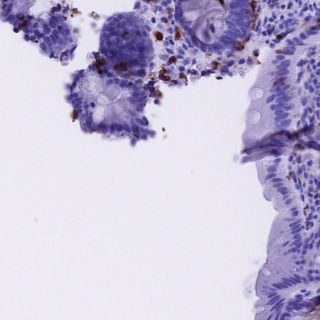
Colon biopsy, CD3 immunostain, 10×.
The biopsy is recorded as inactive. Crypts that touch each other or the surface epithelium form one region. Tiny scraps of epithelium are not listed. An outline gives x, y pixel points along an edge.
Epithelium makes up about 60% of the tissue, in 4 regions, 3 cut by the border.
Epithelium:
0,0 1,20 44,55 62,56 74,42 67,0
123,11 104,24 99,55 71,75 65,91 71,116 83,132 127,139 136,146 153,139 155,131 145,113 145,87 127,77 149,67 154,42 144,20
175,0 177,21 191,42 204,52 221,53 248,41 253,28 252,0
313,24 267,55 248,92 241,155 255,165 262,196 276,212 254,283 253,319 319,319 319,220 307,229 287,168 299,114 296,67 318,32